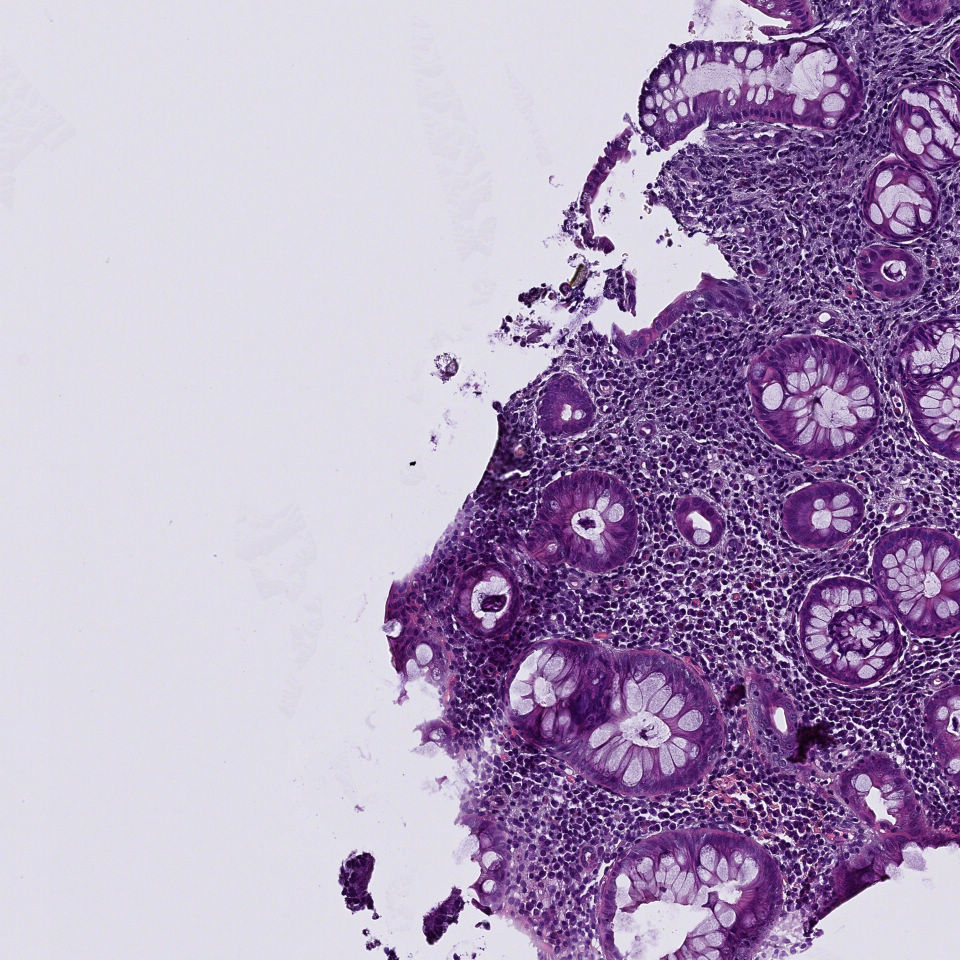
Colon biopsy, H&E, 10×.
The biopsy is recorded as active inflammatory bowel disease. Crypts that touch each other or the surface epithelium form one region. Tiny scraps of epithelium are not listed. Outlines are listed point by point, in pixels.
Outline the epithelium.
864,88 832,38 817,37 809,0 739,0 786,25 762,27 766,43 696,40 675,48 645,84 638,122 663,148 702,125 746,121 831,133 859,111; excluding 738,72 740,80 735,88 690,93 685,87 685,81 692,73 706,67 732,66; excluding 826,58 825,63 827,67 821,74 821,84 815,88 815,95 813,97 802,96 795,91 779,88 769,80 769,75 779,64 786,63 785,71 791,73 807,57 823,54
934,79 911,86 908,93 925,98 927,104 903,99 888,120 896,156 871,174 862,212 866,222 890,240 913,240 935,224 940,200 932,178 959,164 959,84
897,9 906,20 923,26 937,20 948,6 949,0 897,0
625,134 617,138 608,146 588,176 579,201 580,207 578,210 586,220 583,223 575,223 573,225 575,230 580,231 583,243 586,247 595,251 601,251 606,255 611,253 615,247 608,238 595,236 591,218 591,205 601,186 617,163 629,156 630,141
861,254 857,262 860,277 877,296 900,300 912,296 921,286 924,272 911,254 883,246 873,246
570,375 552,379 538,407 539,425 552,436 575,436 588,429 594,419 594,406 589,395
748,292 734,281 725,282 704,273 695,290 683,294 670,304 650,326 631,334 614,326 610,342 620,354 633,356 644,350 677,320 695,311 726,310 738,315 747,313 751,308
781,341 747,373 760,425 782,447 814,460 859,449 883,414 878,384 863,360 821,336
941,316 917,325 894,362 916,430 933,450 959,461 959,317
585,470 560,478 545,490 525,552 545,565 570,564 601,573 625,563 632,554 638,514 617,479
680,500 675,507 674,519 683,536 700,549 714,547 726,528 723,518 702,498 691,496
851,486 823,482 796,493 783,511 788,532 813,549 833,547 849,539 865,512 863,498
404,579 391,587 385,607 384,629 396,670 404,679 425,678 428,682 437,684 445,678 448,670 446,653 441,644 423,630 410,613 409,583
497,562 478,565 464,574 452,601 452,610 471,634 488,639 505,633 518,616 523,601 515,575
959,540 921,527 894,531 874,550 869,582 835,577 817,584 800,611 799,631 813,667 863,687 901,656 900,623 928,638 959,629
431,722 423,732 423,740 428,744 435,744 450,755 454,755 456,748 455,745 450,742 450,734 447,726 440,721
507,675 504,709 513,728 621,794 667,794 693,784 725,738 711,691 694,670 660,652 543,640 529,645; excluding 648,680 660,680 662,684 659,688 667,694 665,704 656,713 669,729 664,750 638,745 626,738 622,725 635,713 630,707 631,688 640,689
760,675 753,683 752,710 756,722 781,747 792,749 798,735 796,709 789,697 777,688 770,678
884,755 856,763 838,784 842,799 877,833 861,854 835,872 840,901 885,880 890,868 903,863 909,848 959,847 959,835 937,833 928,826 900,768; excluding 872,788 875,788 879,791 880,797 886,806 886,812 895,819 894,822 891,822 887,819 877,819 876,814 866,801 866,797 870,793
949,685 926,703 925,724 940,767 959,789 959,685
367,853 350,858 341,870 340,881 343,885 343,894 348,906 354,911 364,906 371,908 373,905 366,891 373,867 373,858
456,889 453,890 452,895 425,919 425,932 428,941 431,943 445,929 445,923 456,921 457,913 463,905 459,891
465,812 461,823 476,843 473,857 480,868 480,875 473,887 482,904 499,903 504,896 511,863 505,836 495,822 482,815
776,861 753,840 686,830 647,839 613,866 603,886 596,936 604,958 623,959 614,933 618,911 631,912 667,894 686,906 705,890 703,907 716,926 696,927 672,959 751,959 783,907
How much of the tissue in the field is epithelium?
About 40%.